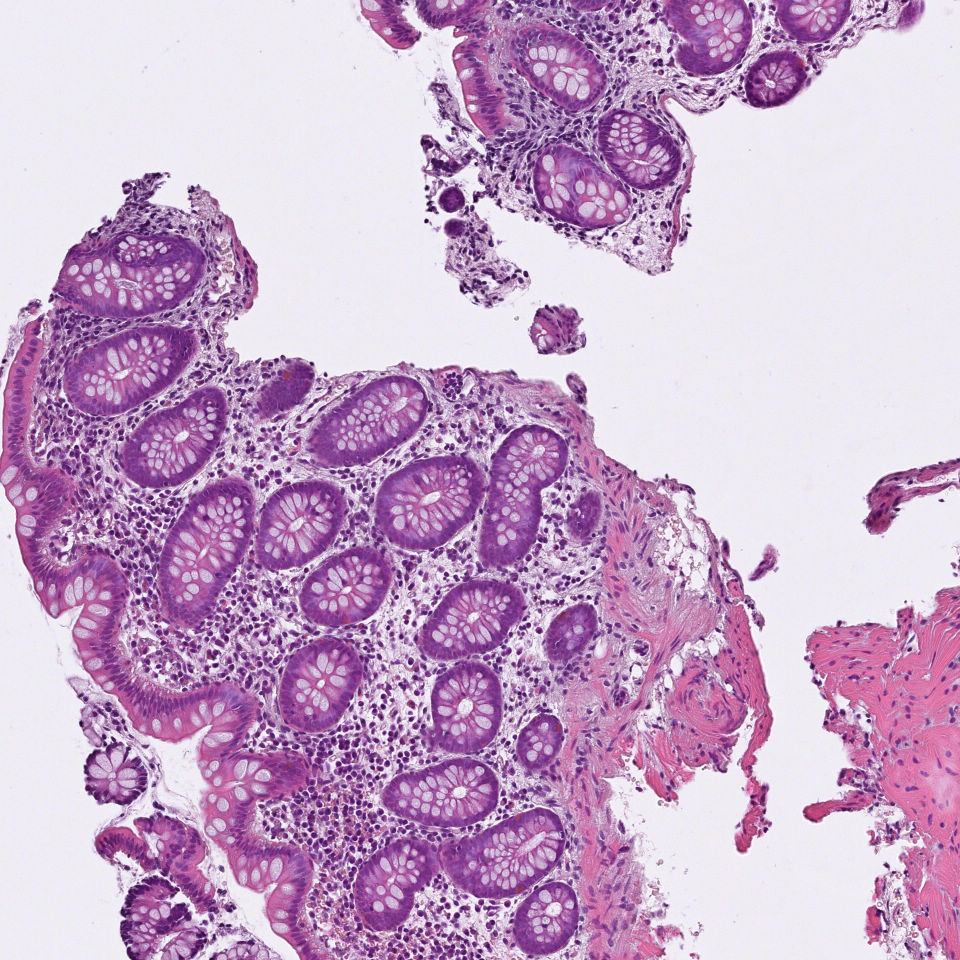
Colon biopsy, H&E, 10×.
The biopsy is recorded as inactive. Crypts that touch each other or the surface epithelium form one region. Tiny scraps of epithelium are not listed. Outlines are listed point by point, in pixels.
Epithelium makes up about 40% of the tissue, in 30 regions, 7 cut by the border.
Epithelium:
360,0 364,17 391,47 406,50 418,41 419,34 403,14 402,0
414,0 429,27 452,27 454,37 463,38 452,53 466,113 486,136 512,135 508,101 490,74 492,57 506,58 534,87 573,111 597,102 607,88 604,65 571,34 543,24 493,28 488,0
676,142 644,114 615,109 598,127 599,149 612,173 570,147 545,147 533,164 536,199 559,221 591,231 612,230 623,225 633,209 626,185 653,191 677,177 683,156
668,0 665,12 684,39 677,53 684,69 708,77 742,61 754,34 754,17 743,0
793,52 778,50 763,55 749,69 745,92 753,106 761,109 783,106 802,90 807,73
772,0 783,27 791,36 805,43 821,43 832,38 845,25 852,10 852,0
921,0 910,1 901,9 896,21 900,30 905,31 909,29 919,18 925,7
206,262 200,248 181,236 117,234 93,249 73,247 55,289 93,316 132,319 177,307 195,291
449,187 440,194 438,198 439,206 442,210 448,213 458,212 462,209 465,202 464,193 457,188
43,314 26,325 8,374 0,483 15,510 15,535 34,591 55,618 80,609 72,638 83,668 104,692 118,700 137,731 175,743 209,728 197,749 197,764 207,784 200,804 202,830 156,812 140,819 135,831 109,827 95,840 95,849 105,860 113,860 121,852 143,869 161,872 144,879 126,897 120,928 130,959 194,959 208,939 206,928 193,918 186,904 171,900 182,892 199,913 212,916 219,912 217,889 201,868 213,843 226,856 239,885 267,894 265,914 270,928 299,959 336,959 307,918 312,863 296,846 271,842 256,829 258,805 300,785 308,774 306,761 297,754 241,751 258,713 256,701 248,693 225,683 180,693 143,676 121,640 129,593 117,565 96,553 63,565 49,549 50,533 71,506 73,491 66,478 37,466 29,456 34,389 50,327
195,336 184,328 156,325 106,339 82,352 68,367 66,394 86,413 105,417 121,414 172,384 197,352
311,366 297,361 281,370 260,393 255,407 257,415 262,419 282,416 300,405 314,382 315,373
421,383 403,375 373,380 322,417 310,434 310,449 332,466 349,467 408,441 431,408
540,309 529,329 529,336 537,350 548,355 557,344 560,331 556,318 548,311
221,391 213,386 201,388 147,419 123,447 127,476 145,487 162,489 196,475 212,457 227,425 229,410
339,489 318,480 288,483 270,497 256,531 256,501 245,482 230,478 197,493 171,529 158,566 168,617 187,627 207,617 254,531 257,557 270,570 298,568 320,556 346,517
470,458 446,455 422,459 383,483 375,520 392,542 405,549 427,551 447,543 474,519 484,495 484,480
538,424 517,428 492,459 478,553 494,567 511,565 529,551 544,511 543,492 567,465 565,440
595,492 583,494 570,507 567,514 567,530 579,541 590,537 602,514 602,502
336,638 303,648 286,668 279,704 284,719 298,729 314,733 336,724 362,681 364,670 357,654
386,559 368,547 353,547 334,555 306,580 300,595 303,611 328,627 356,623 373,615 383,603 392,580
518,589 498,580 471,580 454,588 423,626 423,651 436,660 452,661 494,649 524,612
591,606 579,604 568,608 553,620 544,639 548,658 554,662 565,662 586,649 598,628 598,620
114,741 96,749 84,765 85,788 100,803 126,806 144,793 149,776 141,758 133,756 128,746
500,785 483,762 453,758 397,776 385,788 382,800 391,812 425,826 460,828 484,820 496,808
481,663 462,663 436,680 431,694 429,740 445,751 474,753 488,745 500,729 503,692 497,676
547,714 535,717 518,737 516,746 518,760 522,766 532,771 550,765 563,743 564,734 560,723 556,718
566,829 557,814 536,808 473,837 447,843 440,850 415,838 399,839 382,848 360,870 354,884 357,910 377,931 394,930 407,920 417,893 431,881 440,861 465,891 487,899 511,898 561,863 568,841
562,882 537,888 516,912 513,936 523,951 535,956 553,954 575,934 581,908 574,890
273,959 267,946 252,939 239,941 215,953 210,959